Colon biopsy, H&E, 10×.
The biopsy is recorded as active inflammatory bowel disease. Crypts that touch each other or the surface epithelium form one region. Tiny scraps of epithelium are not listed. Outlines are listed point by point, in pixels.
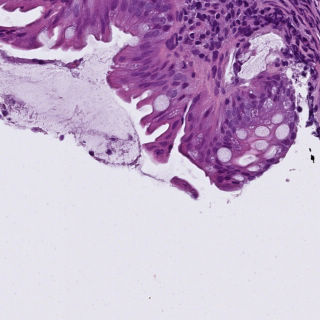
Epithelium:
(0, 0) (0, 9) (10, 13) (40, 9) (24, 25) (0, 25) (0, 41) (20, 50) (79, 50) (90, 39) (109, 42) (113, 27) (129, 35) (107, 78) (124, 101) (135, 100) (139, 111) (150, 107) (140, 120) (147, 136) (166, 127) (144, 147) (164, 163) (183, 129) (180, 152) (223, 191) (241, 189) (286, 156) (299, 129) (296, 87) (303, 79) (306, 125) (314, 124) (318, 66) (272, 21) (233, 43) (226, 95) (214, 98) (189, 65) (165, 51) (176, 17) (172, 0)
Epithelium makes up about 55% of the tissue, in 1 region, 1 cut by the border.